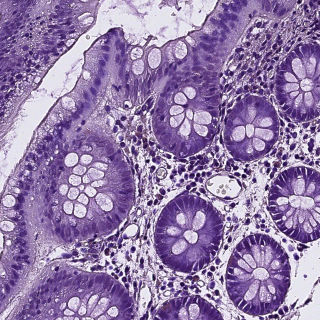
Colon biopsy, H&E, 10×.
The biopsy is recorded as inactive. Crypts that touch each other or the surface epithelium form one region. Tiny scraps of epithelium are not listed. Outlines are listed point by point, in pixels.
Epithelium:
(300, 0) (219, 0) (200, 26) (160, 46) (131, 41) (120, 28) (94, 41) (74, 87) (42, 120) (0, 195) (0, 314) (35, 263) (34, 197) (40, 228) (60, 245) (111, 233) (133, 206) (136, 183) (121, 151) (100, 132) (69, 131) (109, 90) (132, 103) (157, 92) (155, 136) (175, 155) (197, 153) (217, 134) (223, 66) (247, 21) (284, 18)
(100, 0) (52, 0) (45, 15) (37, 13) (40, 0) (0, 0) (0, 134) (19, 102) (18, 88) (90, 29) (86, 21) (97, 16)
(257, 96) (240, 100) (228, 113) (224, 124) (226, 147) (232, 156) (245, 163) (264, 157) (280, 136) (280, 121) (275, 109)
(318, 43) (297, 46) (277, 69) (274, 81) (280, 106) (287, 115) (301, 122) (319, 116)
(178, 196) (163, 209) (157, 220) (154, 247) (168, 267) (178, 272) (193, 273) (209, 264) (218, 253) (225, 225) (219, 211) (208, 201) (198, 196)
(264, 234) (249, 235) (237, 245) (225, 275) (230, 300) (255, 317) (275, 311) (285, 301) (291, 284) (289, 255)
(292, 167) (270, 187) (267, 210) (280, 231) (307, 244) (319, 239) (319, 172)
(9, 319) (135, 319) (136, 308) (129, 292) (108, 274) (61, 265) (32, 288)
(152, 319) (224, 319) (218, 310) (199, 296) (184, 296) (168, 301)
Epithelium makes up about 60% of the tissue, in 9 regions, 6 cut by the border.